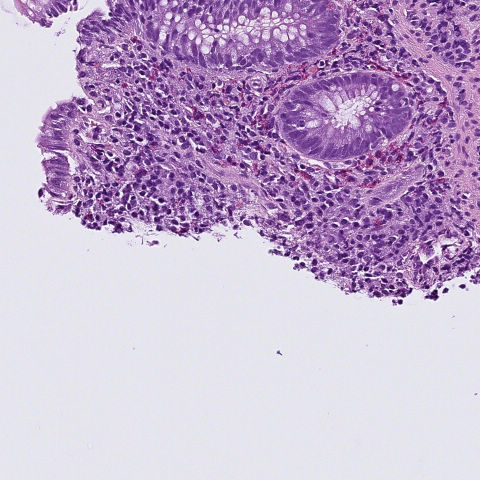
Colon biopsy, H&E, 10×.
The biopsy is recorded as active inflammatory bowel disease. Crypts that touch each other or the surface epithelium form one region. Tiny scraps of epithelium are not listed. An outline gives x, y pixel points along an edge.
Epithelium:
13,0 21,13 41,25 67,12 73,0
71,102 60,104 46,116 39,137 41,150 50,154 43,161 46,186 50,194 56,198 63,197 71,187 71,168 67,152 71,127 78,113
76,26 90,48 135,34 193,68 240,73 322,56 338,41 340,14 330,0 106,0 106,18 95,11
410,100 392,78 341,74 292,92 279,110 281,130 304,155 338,162 399,136 411,118
Epithelium makes up about 25% of the tissue, in 4 regions, 2 cut by the border.